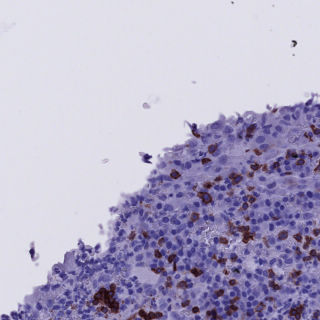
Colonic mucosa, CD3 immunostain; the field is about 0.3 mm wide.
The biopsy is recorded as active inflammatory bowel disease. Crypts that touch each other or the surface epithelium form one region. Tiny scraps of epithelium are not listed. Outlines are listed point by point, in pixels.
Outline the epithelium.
There is no epithelium in this field.